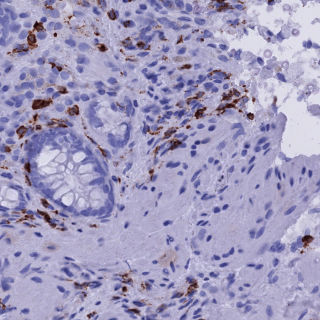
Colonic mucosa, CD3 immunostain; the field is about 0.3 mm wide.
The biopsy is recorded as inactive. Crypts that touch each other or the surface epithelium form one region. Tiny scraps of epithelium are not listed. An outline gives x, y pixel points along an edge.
Epithelium:
0,0 0,52 9,46 13,39 14,34 16,32 16,16 11,7 5,5
125,93 93,96 86,104 84,116 94,144 76,129 58,124 38,132 24,148 23,170 31,189 76,220 102,220 117,207 102,157 125,149 135,135 137,111
1,176 0,216 7,216 13,219 20,218 29,207 27,194 21,185 12,177
311,250 298,261 296,278 319,302 319,251
Epithelium makes up about 10% of the tissue, in 4 regions, 3 cut by the border.